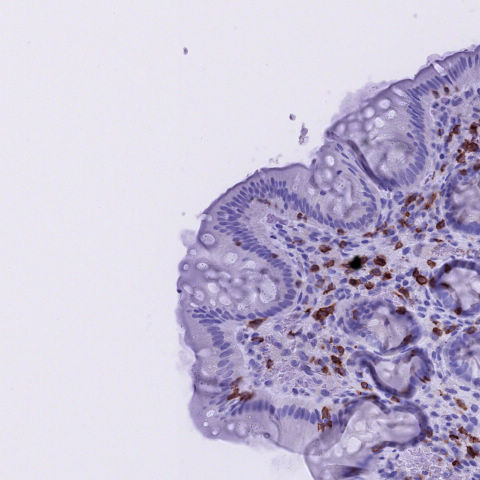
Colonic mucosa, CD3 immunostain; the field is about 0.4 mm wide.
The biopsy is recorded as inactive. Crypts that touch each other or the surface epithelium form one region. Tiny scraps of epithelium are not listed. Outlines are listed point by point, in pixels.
Epithelium:
479,47 435,59 415,77 345,107 309,164 264,169 206,211 178,283 179,319 195,357 191,414 206,436 259,438 292,449 315,479 374,479 382,452 425,439 427,418 412,403 388,406 365,396 315,407 248,392 233,331 282,313 295,297 293,270 261,219 274,212 332,229 367,228 376,214 368,181 399,188 422,177 429,107 440,95 479,82
479,164 454,176 445,192 446,216 454,228 464,233 479,234
354,305 346,313 345,326 351,334 373,346 375,351 351,353 347,357 348,369 366,368 385,393 411,396 432,375 431,362 420,344 422,333 419,323 409,312 387,299 367,300
453,262 436,274 432,289 449,310 460,315 479,312 479,265
470,330 444,347 444,355 458,378 479,387 479,330
Epithelium makes up about 55% of the tissue, in 5 regions, 4 cut by the border.